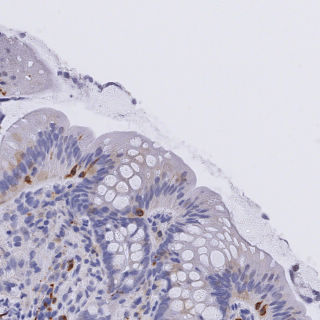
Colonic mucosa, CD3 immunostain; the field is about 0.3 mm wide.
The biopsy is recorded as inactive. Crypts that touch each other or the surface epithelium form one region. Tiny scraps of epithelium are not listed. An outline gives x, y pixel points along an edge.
Epithelium:
(0, 31) (0, 206) (28, 187) (76, 179) (66, 205) (91, 223) (106, 292) (130, 297) (153, 274) (152, 319) (230, 319) (238, 301) (260, 319) (312, 319) (286, 269) (176, 153) (134, 130) (97, 136) (52, 107) (4, 127) (4, 103) (59, 85) (33, 46)
(109, 303) (104, 299) (100, 299) (84, 310) (76, 319) (111, 319)
Epithelium makes up about 65% of the tissue, in 2 regions, 2 cut by the border.